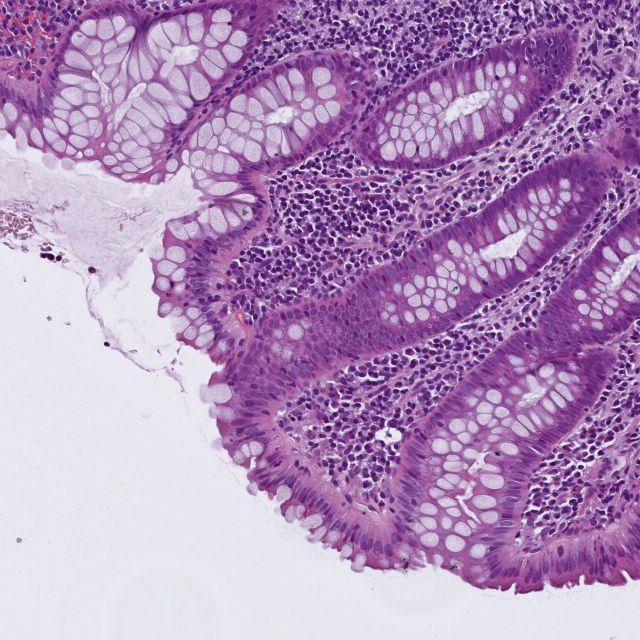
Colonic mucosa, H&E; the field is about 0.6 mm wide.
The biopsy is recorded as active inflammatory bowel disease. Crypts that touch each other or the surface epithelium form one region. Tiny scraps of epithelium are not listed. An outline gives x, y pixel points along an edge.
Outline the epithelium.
0,71 1,132 129,184 191,171 203,204 166,224 152,261 157,312 183,320 178,340 221,367 207,382 228,394 213,402 221,443 284,517 314,520 317,541 355,566 431,564 483,590 639,580 639,504 609,533 531,556 516,548 536,465 613,368 599,345 639,317 639,207 561,286 535,330 512,336 413,432 375,517 301,471 275,427 312,382 444,332 533,276 604,200 610,166 639,166 639,107 614,119 598,156 544,166 343,293 243,329 226,306 224,271 264,224 264,177 324,148 353,119 365,83 355,63 298,57 225,90 286,0 157,14 107,2 74,23 36,83; excluding 526,232 526,235 514,256 485,258 482,255 482,252 491,245 496,245 508,236 513,235 520,230 524,230
577,37 566,29 540,32 432,71 375,112 356,150 371,165 403,171 475,154 564,86 575,67; excluding 489,93 489,96 487,98 483,98 479,102 480,106 472,112 467,114 462,113 450,122 448,122 446,120 447,110 458,99 467,98 475,93 482,92
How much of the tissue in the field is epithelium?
About 55%.